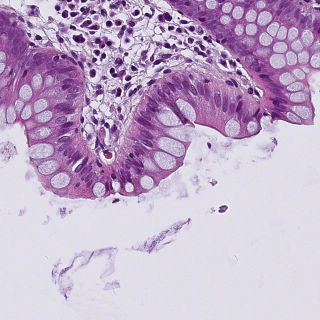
Colonic mucosa, H&E; the field is about 0.3 mm wide.
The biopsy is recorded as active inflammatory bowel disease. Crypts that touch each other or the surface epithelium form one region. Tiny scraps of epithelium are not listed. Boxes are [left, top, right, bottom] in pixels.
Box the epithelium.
[0, 0, 319, 199]
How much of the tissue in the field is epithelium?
About 60%.